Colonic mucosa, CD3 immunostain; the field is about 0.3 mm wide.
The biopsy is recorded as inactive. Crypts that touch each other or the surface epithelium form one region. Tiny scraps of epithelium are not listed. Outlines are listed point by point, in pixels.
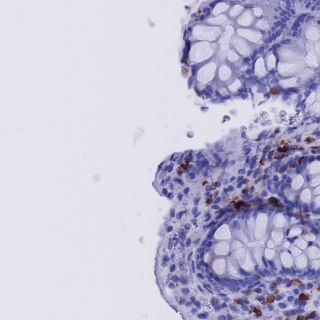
Epithelium makes up about 45% of the tissue, in 2 regions, 2 cut by the border.
Epithelium:
208,0 183,33 181,60 196,96 224,104 279,95 319,125 306,102 319,91 319,64 286,75 278,70 319,41 319,0; excluding 223,14 231,23 234,29 234,36 243,39 249,51 246,55 241,55 236,61 230,61 219,53 219,41 216,39 213,41 211,46 214,53 210,58 216,64 217,68 213,79 204,85 197,78 202,64 192,61 190,51 197,41 193,36 193,29 198,25 207,26 210,18
319,155 279,168 278,201 220,210 197,251 210,280 231,292 277,275 319,280 319,221 306,217 319,216; excluding 264,213 267,215 268,222 264,235 265,241 264,244 260,247 261,251 260,259 257,260 255,258 255,248 253,246 248,247 243,241 243,239 245,237 250,242 253,242 255,240 254,229 256,224 256,219 259,214